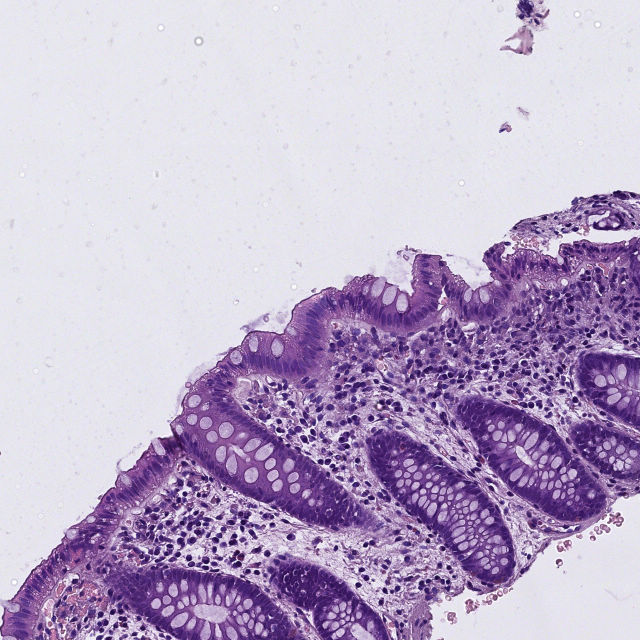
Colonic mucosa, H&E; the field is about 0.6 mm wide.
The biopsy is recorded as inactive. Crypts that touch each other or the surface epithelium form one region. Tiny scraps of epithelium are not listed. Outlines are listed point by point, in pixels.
Epithelium:
639,237 619,243 569,242 554,256 528,250 508,253 496,245 484,256 490,279 477,286 455,275 438,255 421,254 415,262 410,292 366,275 305,300 283,331 250,333 193,386 170,425 171,434 155,440 134,466 121,472 94,510 73,526 4,608 1,639 34,639 43,607 60,583 108,548 124,520 168,482 182,460 194,461 232,489 310,526 336,533 379,534 384,524 241,408 236,400 240,381 250,377 285,379 298,391 307,392 330,364 327,342 334,323 362,322 401,334 429,326 445,312 483,323 502,315 522,287 533,282 562,284 594,264 622,263 639,299
585,216 585,222 589,226 604,231 616,230 621,227 625,221 624,217 618,211 606,208 592,210
586,355 580,361 576,378 588,400 639,430 639,359 626,354
370,437 369,466 397,502 443,541 469,575 490,585 506,582 513,575 517,552 499,508 486,493 406,434 383,431
456,402 453,414 475,441 492,471 517,495 566,523 588,523 600,517 607,504 604,487 553,427 525,411 481,395 467,395
571,430 576,447 596,469 622,482 639,482 639,440 591,421 577,424
109,575 118,597 177,639 306,639 247,580 183,568 125,568
268,566 272,585 312,613 322,639 391,639 378,613 328,570 292,555 280,555
Epithelium makes up about 45% of the tissue, in 8 regions, 5 cut by the border.